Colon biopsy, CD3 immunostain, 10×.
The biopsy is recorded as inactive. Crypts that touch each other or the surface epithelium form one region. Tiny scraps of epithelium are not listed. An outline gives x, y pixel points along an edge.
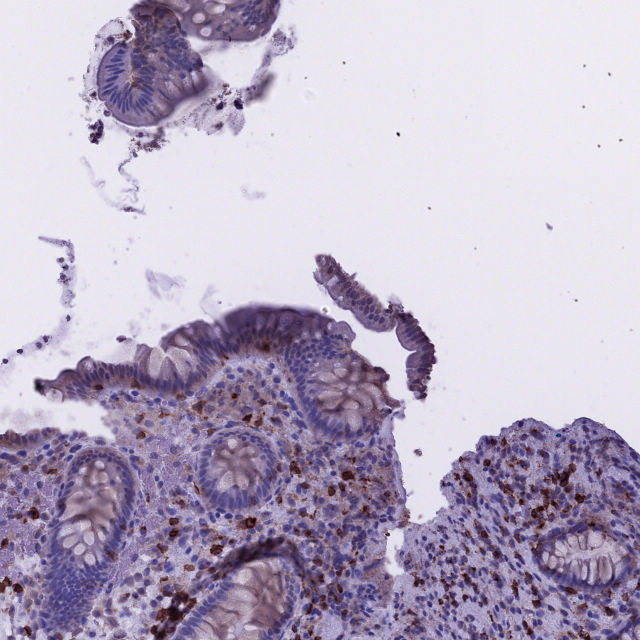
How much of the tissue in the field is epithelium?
About 35%.
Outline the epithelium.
101,103 124,123 149,126 211,95 218,79 188,39 205,42 208,49 252,41 270,27 278,0 135,4 133,36 110,45 99,61 95,87
318,255 314,260 317,269 313,277 340,309 349,312 365,328 376,333 393,332 408,352 406,369 411,383 422,386 433,369 435,351 414,316 394,301 382,302 332,258
389,414 386,377 353,347 355,333 348,324 315,311 245,307 213,323 180,327 158,349 130,344 116,361 86,357 36,387 60,402 86,401 123,387 177,396 201,387 230,361 265,357 279,365 309,425 322,437 358,446
58,429 50,425 28,427 25,432 18,432 13,428 8,428 0,433 0,450 32,451 39,449 56,437
107,447 79,455 57,502 44,591 51,626 59,632 75,631 115,572 136,505 136,477 125,458
224,431 208,442 197,462 200,493 214,508 248,513 263,504 273,490 279,472 277,453 270,442 256,433
294,556 284,549 254,551 233,563 171,639 279,639 298,600
532,552 538,570 568,589 610,591 623,586 637,569 628,540 598,521 583,520 553,530
639,612 634,614 619,630 609,635 607,639 639,639